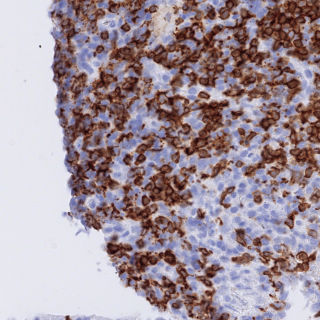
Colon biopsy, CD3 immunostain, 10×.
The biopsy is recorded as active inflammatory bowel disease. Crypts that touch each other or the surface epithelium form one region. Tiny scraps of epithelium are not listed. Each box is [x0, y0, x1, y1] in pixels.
Epithelium:
[31, 314, 141, 319]
Epithelium makes up under 5% of the tissue, in 1 region, 1 cut by the border.